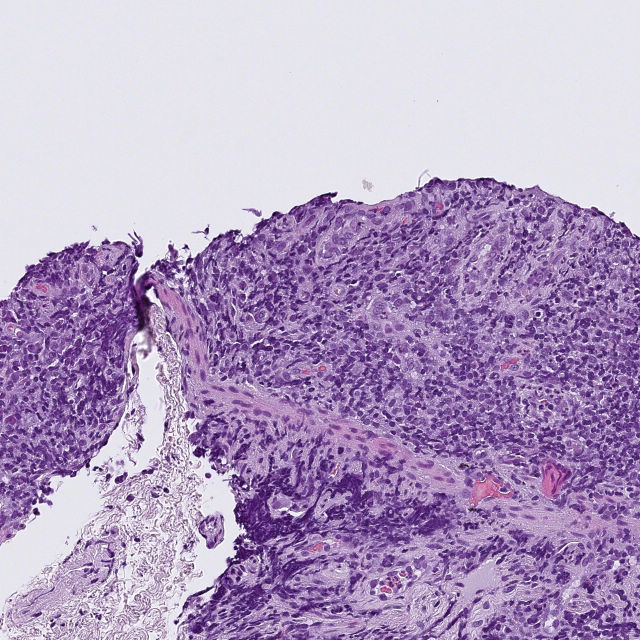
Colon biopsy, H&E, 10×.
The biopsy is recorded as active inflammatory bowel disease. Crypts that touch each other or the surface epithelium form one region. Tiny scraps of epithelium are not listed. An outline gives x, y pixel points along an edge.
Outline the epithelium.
There is no epithelium in this field.